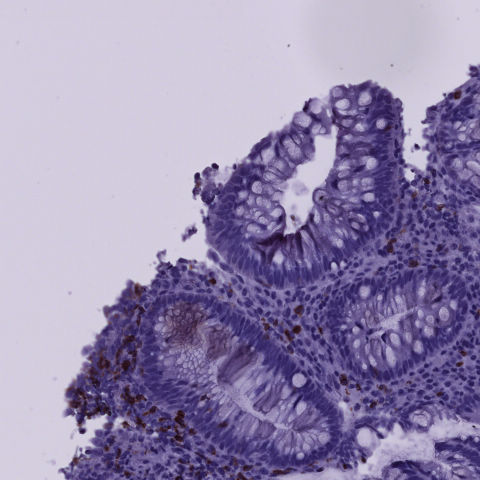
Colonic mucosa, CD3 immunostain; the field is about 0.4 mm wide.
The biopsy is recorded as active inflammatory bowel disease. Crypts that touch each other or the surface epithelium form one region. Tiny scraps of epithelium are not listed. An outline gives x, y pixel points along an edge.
Epithelium makes up about 55% of the tissue, in 4 regions, 2 cut by the border.
Epithelium:
387,90 368,79 335,86 255,146 206,225 208,242 234,270 277,289 304,287 381,238 396,210 402,120; excluding 333,139 334,158 327,182 315,192 313,207 305,221 291,231 290,218 284,206 288,182 301,166 313,160 318,138
479,84 472,93 443,116 435,137 447,175 455,185 477,198 479,197
145,314 142,381 156,401 228,453 276,469 324,464 356,472 392,435 463,425 465,431 434,443 430,459 393,459 367,479 479,479 479,390 421,400 393,416 364,415 345,431 341,411 311,373 230,303 177,293 156,300
463,279 427,267 362,278 340,289 324,313 338,362 364,381 387,382 407,374 461,334 469,312